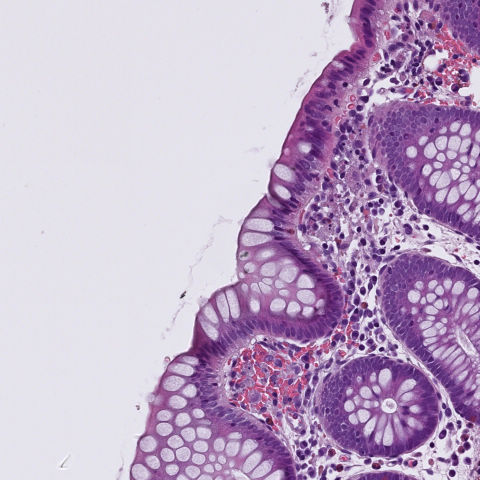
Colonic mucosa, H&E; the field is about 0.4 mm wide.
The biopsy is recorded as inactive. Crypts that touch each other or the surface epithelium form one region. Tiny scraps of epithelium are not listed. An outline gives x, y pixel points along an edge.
Epithelium:
(402, 0) (354, 0) (353, 41) (304, 98) (288, 132) (288, 159) (274, 164) (266, 194) (240, 227) (236, 280) (201, 306) (190, 347) (159, 380) (129, 479) (297, 479) (288, 448) (227, 396) (223, 368) (257, 337) (308, 342) (342, 316) (341, 288) (304, 248) (299, 220) (320, 186) (335, 120) (375, 62) (391, 7)
(377, 107) (364, 127) (376, 161) (423, 214) (479, 243) (479, 111) (403, 101)
(422, 0) (432, 10) (439, 12) (454, 37) (453, 44) (479, 59) (479, 0)
(408, 252) (383, 275) (385, 320) (444, 386) (457, 412) (479, 425) (479, 279) (443, 259)
(324, 380) (315, 412) (340, 446) (360, 455) (392, 458) (411, 452) (438, 425) (436, 390) (410, 364) (383, 356) (360, 357)
Epithelium makes up about 60% of the tissue, in 5 regions, 4 cut by the border.